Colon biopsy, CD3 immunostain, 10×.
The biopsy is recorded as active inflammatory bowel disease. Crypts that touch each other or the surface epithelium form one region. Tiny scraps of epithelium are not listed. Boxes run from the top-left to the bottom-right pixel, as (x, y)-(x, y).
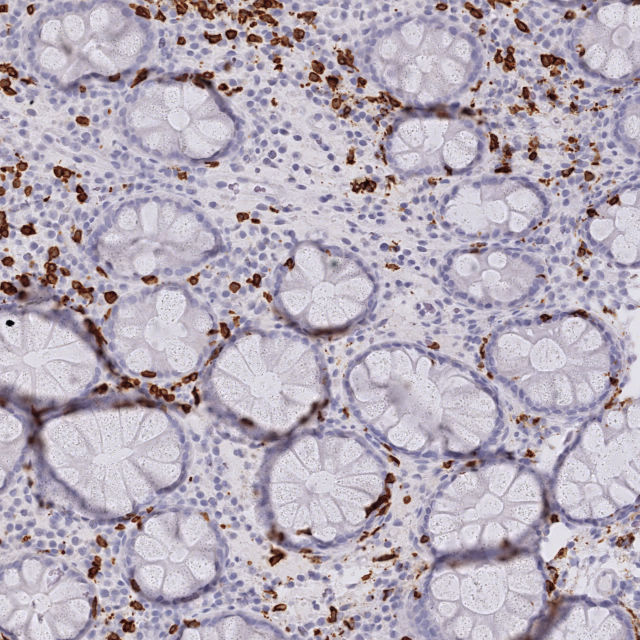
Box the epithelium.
(24, 0)-(158, 97)
(115, 69)-(247, 168)
(357, 13)-(553, 312)
(533, 0)-(639, 87)
(612, 91)-(639, 161)
(0, 194)-(639, 639)
(582, 180)-(639, 271)
(0, 552)-(100, 639)
(170, 610)-(293, 639)
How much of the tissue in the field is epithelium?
About 55%.